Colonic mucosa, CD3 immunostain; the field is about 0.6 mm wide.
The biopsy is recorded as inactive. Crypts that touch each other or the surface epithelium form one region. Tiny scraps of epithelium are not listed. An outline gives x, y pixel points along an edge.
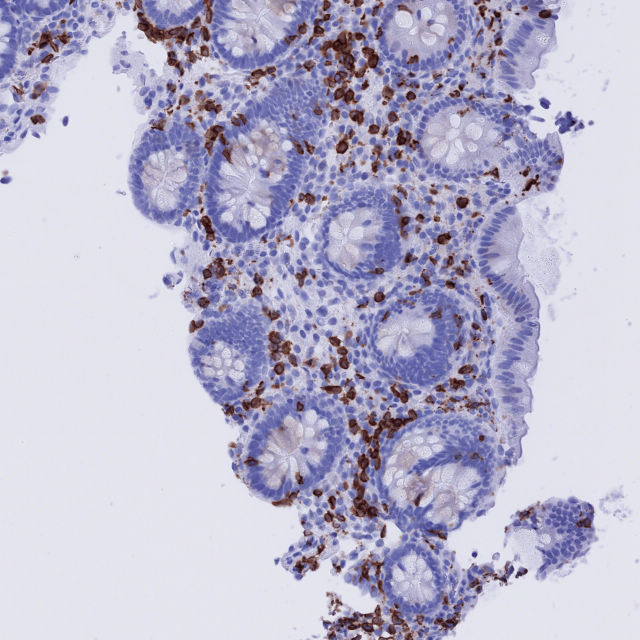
Epithelium makes up about 45% of the tissue, in 13 regions, 5 cut by the border.
Epithelium:
71,0 0,0 0,83 14,72 23,43 14,11 46,19 63,10
325,87 312,77 289,76 249,101 220,135 204,178 205,140 197,126 184,120 153,127 128,166 135,209 158,225 171,224 190,212 203,185 206,213 223,238 247,244 269,233 290,210 321,137
143,9 158,25 178,27 195,17 207,0 143,0
211,39 233,68 263,67 298,40 319,0 215,0
470,95 433,101 416,124 412,148 433,180 467,185 494,178 516,190 486,221 474,250 478,275 506,319 493,371 502,434 453,411 421,414 390,430 374,469 390,520 437,539 489,505 498,475 523,457 541,360 541,301 521,259 526,234 518,205 555,192 565,163 559,132 539,137 527,120
388,3 376,40 391,63 412,73 433,74 461,52 472,25 464,0
564,0 517,0 520,17 497,53 496,78 508,97 533,89 536,71 558,48 556,22
388,186 364,185 328,208 316,236 320,263 357,282 382,278 401,263 406,218 401,197
254,304 206,326 189,347 194,373 218,402 243,398 265,372 268,320
442,291 408,295 374,319 369,347 386,375 427,387 449,372 452,354 464,336 459,302
306,395 269,409 255,426 244,464 250,489 281,505 292,504 298,495 320,483 344,448 343,420 322,401
592,503 573,496 551,498 519,512 507,527 509,536 527,533 533,536 532,544 539,556 535,573 538,581 579,559 595,542 596,509
410,542 385,558 379,588 392,609 405,617 421,618 441,608 447,598 448,576 440,559 428,547